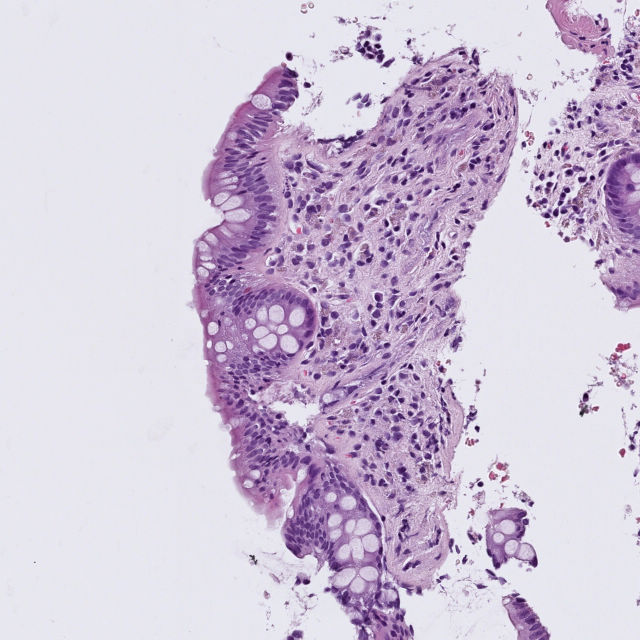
Colon biopsy, H&E, 10×.
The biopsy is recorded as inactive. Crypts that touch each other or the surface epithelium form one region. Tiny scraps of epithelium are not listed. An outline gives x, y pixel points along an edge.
Epithelium:
282,65 235,112 204,180 224,215 193,250 209,395 229,429 230,464 243,494 270,518 285,518 283,540 296,558 327,565 329,591 353,615 358,639 401,639 396,602 385,592 383,528 357,481 337,465 285,448 256,399 299,360 318,322 304,293 262,276 286,214 276,137 299,93 297,74
639,152 616,161 609,170 604,187 605,208 622,251 625,269 607,286 607,290 620,309 639,308
500,508 493,514 486,529 487,551 499,565 514,559 519,562 520,568 523,564 535,568 538,565 537,553 530,543 523,540 529,524 526,513 516,507
508,595 505,607 517,633 517,639 550,639 547,629 524,598 518,593
Epithelium makes up about 30% of the tissue, in 4 regions, 3 cut by the border.